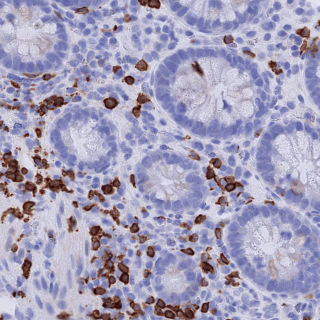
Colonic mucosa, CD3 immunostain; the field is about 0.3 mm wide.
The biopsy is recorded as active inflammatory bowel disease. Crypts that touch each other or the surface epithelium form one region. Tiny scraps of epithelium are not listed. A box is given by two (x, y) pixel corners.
Epithelium:
(0, 0)-(70, 75)
(50, 107)-(118, 172)
(154, 47)-(270, 139)
(165, 0)-(268, 33)
(256, 121)-(319, 211)
(304, 41)-(319, 111)
(135, 151)-(208, 212)
(152, 253)-(202, 305)
(227, 204)-(319, 295)
Epithelium makes up about 35% of the tissue, in 9 regions, 5 cut by the border.